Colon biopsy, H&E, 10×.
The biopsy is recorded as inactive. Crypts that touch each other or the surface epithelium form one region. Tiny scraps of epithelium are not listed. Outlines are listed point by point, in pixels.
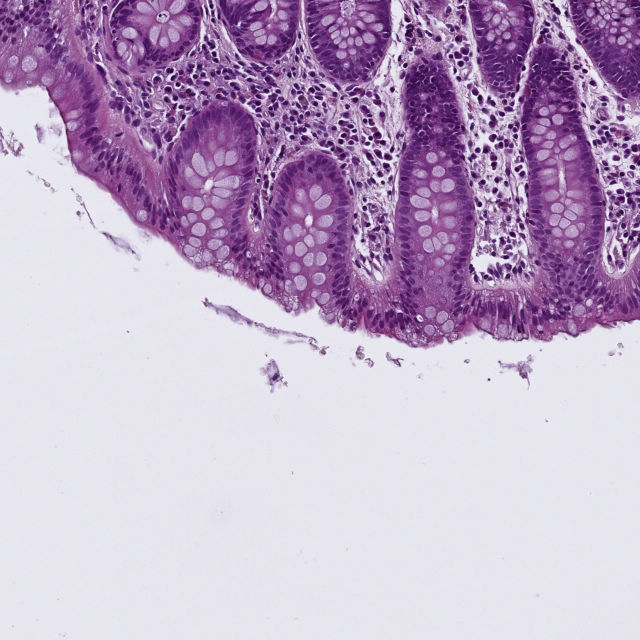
Epithelium makes up about 65% of the tissue, in 6 regions, 6 cut by the border.
Epithelium:
0,0 0,83 45,90 77,170 193,267 235,278 287,308 317,307 329,324 411,346 470,333 542,341 639,321 639,252 626,272 608,271 598,167 574,74 554,48 535,50 523,93 531,282 490,288 472,280 478,225 465,119 447,65 431,55 404,81 409,137 393,256 383,280 368,280 353,264 355,202 331,157 313,151 287,165 255,229 249,210 259,135 247,110 230,101 209,106 157,167 111,112 80,49 86,28 75,0
103,28 105,47 118,67 134,74 152,71 185,55 197,43 204,14 202,2 124,0
216,0 232,41 245,57 268,62 293,46 301,0
305,0 306,36 320,67 342,83 367,81 381,65 393,38 390,0
469,0 482,79 496,96 508,98 516,90 534,38 530,0
569,0 577,41 599,74 627,101 639,102 639,0